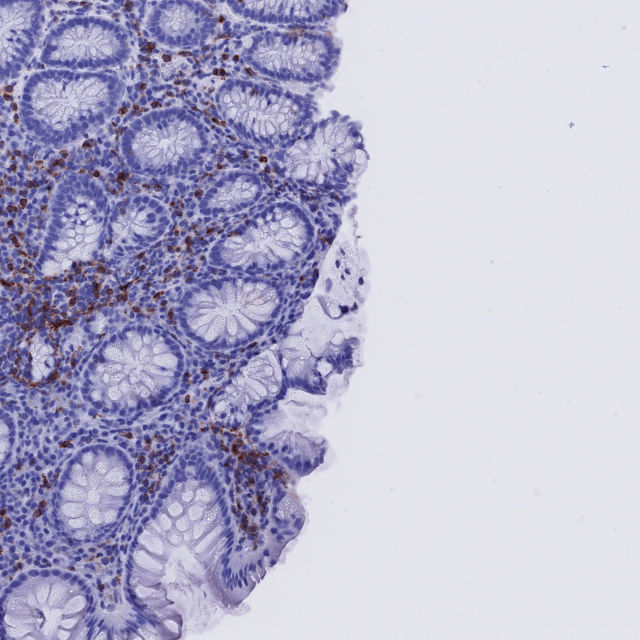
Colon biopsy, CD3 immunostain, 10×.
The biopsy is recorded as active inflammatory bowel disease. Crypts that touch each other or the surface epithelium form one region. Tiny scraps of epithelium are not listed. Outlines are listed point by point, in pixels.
Epithelium:
40,0 0,0 0,82 17,76 33,55 44,19
112,21 73,18 46,38 41,58 51,69 28,80 20,102 21,121 45,144 75,142 115,113 122,83 99,69 123,63 131,48 123,28
202,123 181,108 153,111 127,128 122,152 137,175 185,175 205,158 210,146
148,19 148,28 153,37 170,47 203,45 218,30 216,15 192,0 163,0 153,9
215,93 218,119 246,139 275,147 270,172 298,188 338,194 369,160 358,124 335,112 317,121 318,108 307,95 243,79 229,80; excluding 318,133 323,135 324,141 326,143 331,140 334,141 334,144 331,148 332,155 326,159 325,167 320,162 314,162 305,157 315,145 315,137
227,0 236,15 261,23 300,27 330,21 345,5 345,0
242,51 246,61 262,74 299,84 330,79 340,60 340,51 330,36 310,31 260,33
166,210 146,195 127,197 109,208 95,181 84,174 72,175 54,196 36,272 47,282 57,283 94,264 108,248 145,247 167,228
298,205 271,204 214,245 209,260 223,273 187,288 177,302 180,329 207,350 237,349 274,324 287,300 275,273 296,269 314,242 311,219
264,184 251,172 229,172 213,182 205,192 200,210 212,218 237,214 259,200
0,312 0,360 9,347 19,338 12,321
359,339 329,340 316,353 305,355 305,305 298,298 274,336 242,360 210,395 208,405 222,422 239,419 247,439 271,457 267,547 254,553 241,548 224,485 206,452 191,447 179,456 129,544 127,607 118,614 106,614 79,575 33,569 0,596 0,639 180,639 186,621 184,606 169,596 169,586 161,581 163,570 151,571 136,562 154,559 163,565 180,549 196,559 204,572 189,573 188,588 204,587 224,607 238,606 303,532 306,510 297,485 325,463 329,449 323,437 288,428 283,405 300,409 303,399 298,393 320,396 327,392 332,376 353,371; excluding 47,586 49,588 49,594 46,604 51,608 63,609 66,604 75,596 81,596 85,604 82,610 74,612 71,615 73,618 77,620 77,622 72,628 67,629 62,626 59,626 51,636 46,636 42,631 46,618 41,608 41,605 37,600 38,590 41,587
40,328 27,330 22,335 27,343 27,361 21,366 21,379 28,385 49,380 57,363 57,343
176,342 148,325 125,326 100,345 88,364 82,396 108,416 138,417 153,410 181,379 184,356
0,408 0,476 13,460 16,445 15,423 11,416
117,447 96,444 81,449 56,484 51,523 71,546 103,545 119,536 136,483 132,462
Epithelium makes up about 55% of the tissue, in 16 regions, 6 cut by the border.